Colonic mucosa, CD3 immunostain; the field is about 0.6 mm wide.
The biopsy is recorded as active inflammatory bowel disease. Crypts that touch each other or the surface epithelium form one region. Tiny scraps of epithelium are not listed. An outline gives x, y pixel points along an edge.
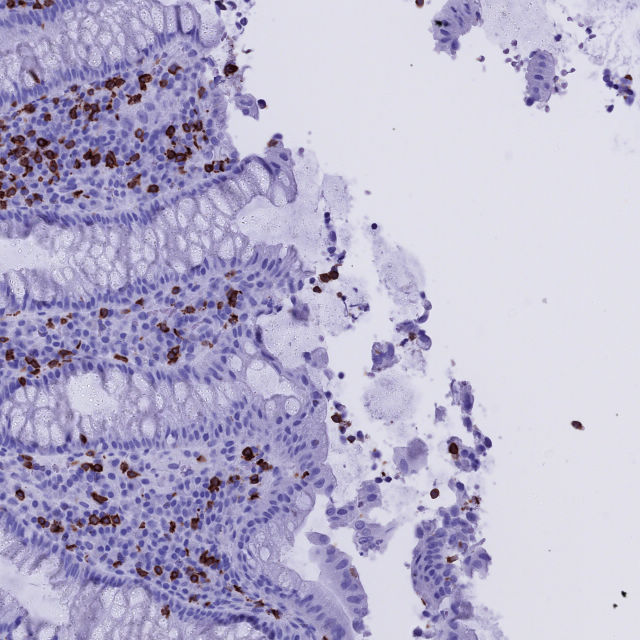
Epithelium makes up about 50% of the tissue, in 10 regions, 5 cut by the border.
Epithelium:
0,16 0,113 133,69 180,41 203,51 222,44 224,68 206,85 204,115 214,157 229,161 215,176 131,207 0,208 0,240 32,240 43,261 0,272 0,320 127,307 230,273 251,274 301,303 314,271 299,248 256,238 242,223 260,209 291,209 302,173 280,133 264,155 245,156 232,139 229,106 251,119 260,106 241,85 238,45 223,40 220,19 189,1 47,0
480,0 449,0 433,18 431,34 438,52 453,57 461,49 460,38 484,21
549,49 537,48 527,59 523,98 527,107 544,104 554,93 559,60
0,379 0,447 51,458 249,441 261,446 284,474 270,483 240,529 234,548 240,576 305,619 317,639 358,639 368,631 371,609 360,572 329,534 306,535 315,579 288,559 319,498 325,499 329,529 350,530 364,558 384,554 397,527 371,515 385,507 379,481 359,481 347,498 350,484 330,461 328,392 320,375 327,355 304,350 290,362 255,320 221,332 196,362 151,367 79,358 41,374
390,343 387,344 385,347 379,344 374,345 372,353 373,368 372,372 370,373 371,376 374,372 380,371 383,368 390,366 395,361 394,347
423,292 420,292 419,296 424,301 425,312 414,320 403,321 398,324 396,327 396,330 398,332 404,332 406,334 406,337 399,343 399,345 402,347 404,347 409,342 413,342 416,340 421,344 422,348 427,349 431,344 431,339 425,331 418,327 420,323 424,322 428,318 428,311 431,307 430,304 426,301 426,296
453,379 449,384 448,395 453,397 454,404 461,407 463,412 462,423 476,439 476,443 473,448 467,447 462,444 458,437 451,436 446,440 446,450 452,456 453,463 457,468 466,472 476,471 481,465 479,457 486,455 486,451 492,446 492,441 488,436 479,431 471,418 474,404 471,386 467,381 457,382
0,503 1,557 19,573 42,574 49,601 65,612 61,621 40,616 0,586 3,639 309,639 280,620 208,609 142,578 91,566
420,437 414,436 403,446 394,449 393,461 395,470 403,477 416,473 426,462 429,448 426,442
452,479 448,486 455,494 453,506 440,509 415,529 418,543 410,582 426,604 447,605 443,639 481,639 475,627 479,616 471,593 475,577 489,575 493,558 466,535 471,528 465,516 466,490